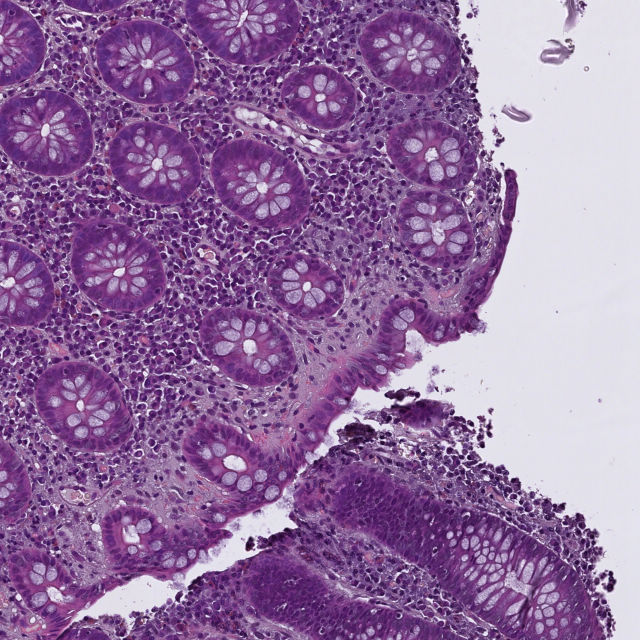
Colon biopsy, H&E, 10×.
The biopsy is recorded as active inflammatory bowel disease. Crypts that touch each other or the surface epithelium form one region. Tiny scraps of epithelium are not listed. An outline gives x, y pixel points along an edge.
Epithelium:
7,102 0,111 0,143 19,166 34,173 59,176 88,161 94,133 88,115 76,101 54,90 42,90
8,0 0,0 0,88 32,76 40,68 47,49 34,19
61,0 70,7 91,13 112,10 129,0
100,39 97,66 116,92 143,105 168,104 187,94 196,69 172,31 149,21 129,21
114,138 108,150 110,168 119,183 134,195 171,205 188,198 201,178 197,155 172,128 142,121
189,23 200,39 221,58 245,66 259,64 285,50 300,25 300,13 293,0 187,0
284,83 282,97 302,120 329,130 351,118 357,95 353,86 340,74 325,66 303,67
362,35 360,46 366,64 377,78 400,91 433,93 449,84 459,71 462,51 458,41 416,14 390,12
414,120 388,140 397,168 428,187 412,192 402,203 399,238 417,260 446,270 459,268 473,255 476,232 461,203 442,192 461,188 472,179 478,153 464,134 446,123
0,240 0,322 19,327 37,323 54,304 52,278 36,254 15,242
515,179 508,180 503,223 495,231 489,253 468,273 455,303 442,312 409,299 391,304 380,318 376,336 330,371 295,421 291,434 274,441 250,439 215,420 198,423 187,436 183,452 220,490 207,507 176,522 160,521 136,506 109,512 102,520 100,535 107,571 94,582 79,582 44,552 28,549 13,555 9,561 13,584 26,609 41,620 38,634 27,639 110,639 77,623 78,613 134,578 152,576 171,582 184,577 231,536 228,526 234,520 279,500 316,454 331,425 353,407 358,390 387,387 393,375 422,361 419,352 408,350 410,333 440,345 477,329 480,310 500,272 513,229 518,198
82,225 71,256 81,290 104,308 125,313 152,305 165,288 164,267 155,247 124,225 100,220
223,148 214,158 212,179 232,212 264,228 290,226 305,214 310,192 289,159 252,139
277,265 268,280 271,295 295,317 304,321 319,319 341,306 345,296 341,278 316,258 298,254
43,375 36,390 39,413 71,447 103,453 130,437 133,426 113,381 88,363 69,362
205,319 200,334 203,349 234,381 269,387 293,370 297,358 292,342 271,318 241,308 220,308
0,438 0,523 10,523 27,508 31,489 22,462
335,483 331,511 341,526 426,569 508,638 606,639 577,573 514,526 375,467 354,466
396,407 399,417 405,423 417,429 429,429 440,426 452,413 451,407 448,404 434,400 409,402
245,572 255,609 309,639 464,639 420,617 352,599 284,554 263,551
Epithelium makes up about 45% of the tissue, in 20 regions, 9 cut by the border.